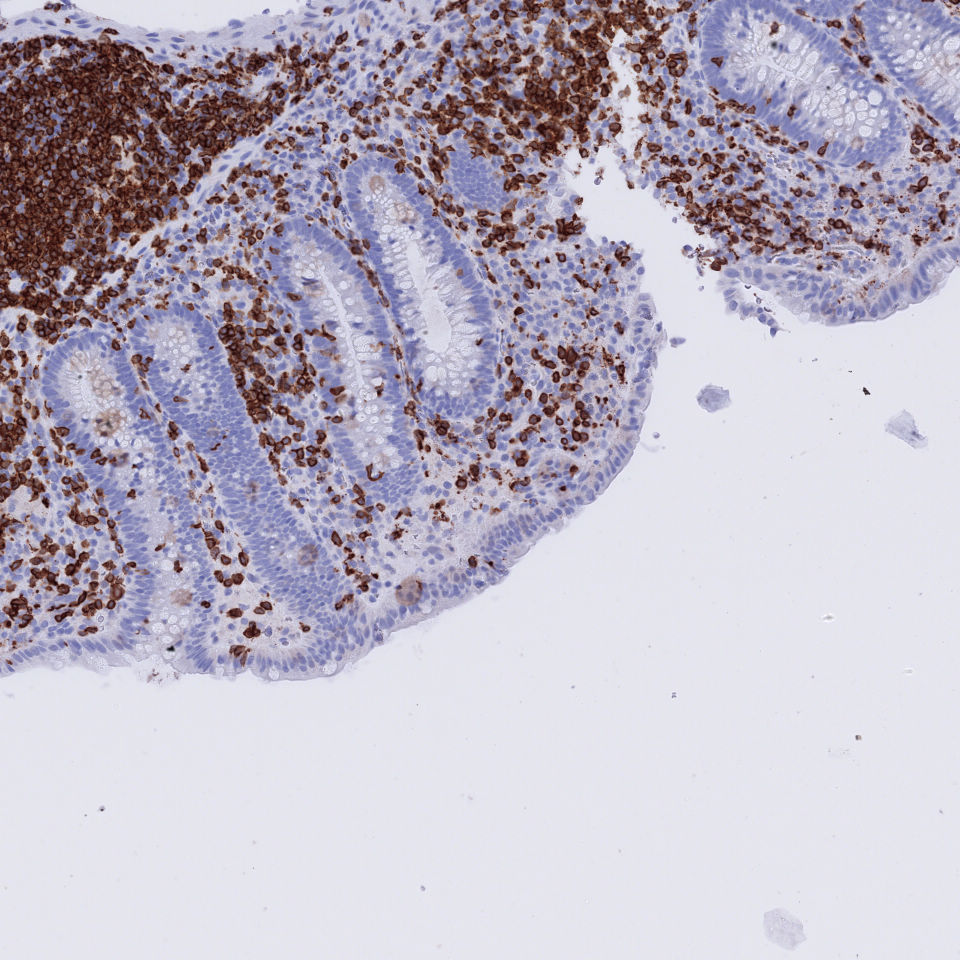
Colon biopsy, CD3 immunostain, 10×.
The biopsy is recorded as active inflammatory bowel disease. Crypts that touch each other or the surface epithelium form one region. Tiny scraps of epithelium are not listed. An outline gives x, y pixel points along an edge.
Epithelium makes up about 35% of the tissue, in 6 regions, 3 cut by the border.
Epithelium:
(704, 19) (709, 90) (806, 153) (878, 170) (907, 136) (899, 103) (808, 15) (856, 12) (887, 73) (959, 139) (959, 19) (938, 0) (719, 0)
(285, 221) (267, 238) (267, 265) (312, 343) (321, 404) (337, 452) (376, 497) (408, 505) (423, 490) (425, 475) (392, 332) (376, 292) (333, 234) (303, 217)
(369, 153) (349, 168) (344, 192) (388, 295) (406, 369) (435, 413) (470, 418) (497, 380) (489, 292) (422, 185) (395, 160); excluding (412, 243) (418, 246) (422, 256) (428, 260) (426, 275) (429, 279) (434, 280) (433, 288) (439, 293) (444, 306) (450, 312) (448, 319) (454, 328) (460, 325) (470, 327) (460, 333) (468, 343) (470, 352) (465, 354) (463, 351) (459, 351) (460, 360) (458, 362) (450, 355) (442, 355) (430, 349) (425, 338) (428, 332) (421, 310) (422, 298) (415, 285) (407, 256) (409, 246)
(454, 146) (448, 154) (449, 173) (458, 192) (481, 212) (494, 214) (506, 209) (514, 197) (502, 177) (478, 150) (461, 144)
(959, 224) (946, 242) (927, 250) (900, 274) (874, 287) (857, 288) (842, 279) (781, 262) (728, 266) (717, 285) (729, 314) (736, 313) (742, 321) (755, 318) (769, 328) (771, 336) (781, 330) (760, 299) (746, 300) (740, 283) (747, 290) (754, 286) (769, 292) (792, 314) (806, 315) (809, 321) (828, 327) (884, 320) (933, 297) (959, 267)
(652, 295) (638, 293) (632, 302) (629, 350) (635, 369) (617, 433) (604, 456) (591, 463) (549, 456) (534, 474) (537, 506) (494, 520) (456, 564) (418, 567) (376, 607) (355, 594) (331, 551) (289, 505) (285, 482) (256, 432) (208, 317) (190, 302) (143, 309) (129, 324) (129, 344) (158, 404) (213, 476) (251, 569) (271, 600) (297, 622) (302, 641) (289, 648) (220, 645) (219, 575) (173, 442) (117, 338) (100, 330) (67, 338) (41, 368) (43, 410) (119, 532) (128, 587) (115, 625) (91, 636) (40, 639) (0, 652) (0, 678) (38, 667) (101, 671) (156, 657) (181, 675) (235, 679) (250, 671) (265, 683) (331, 679) (393, 633) (435, 619) (448, 607) (499, 585) (542, 538) (559, 533) (576, 511) (602, 495) (630, 462) (651, 402) (658, 355) (669, 339) (656, 319)